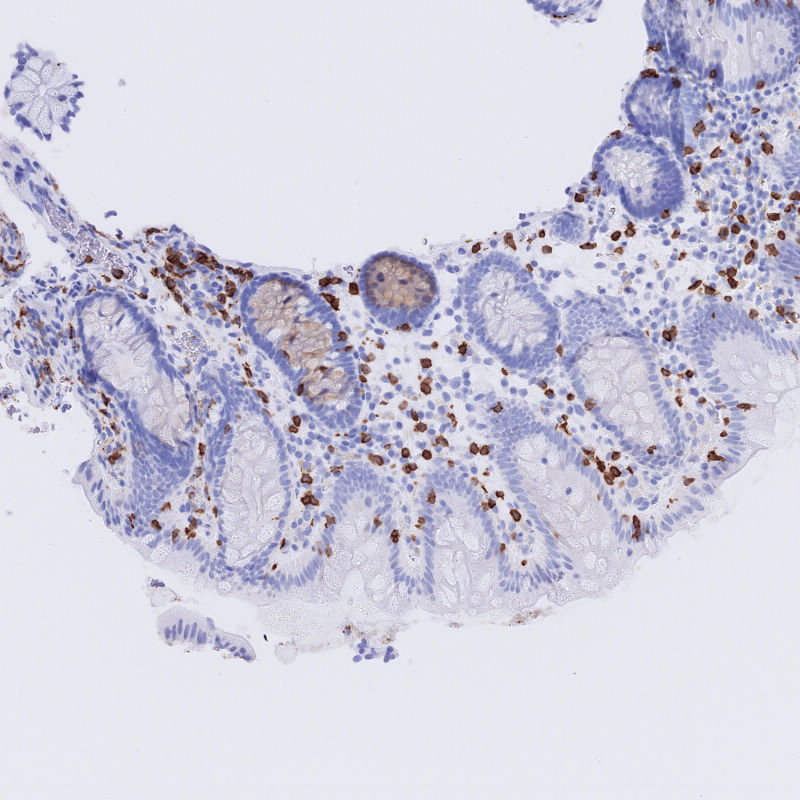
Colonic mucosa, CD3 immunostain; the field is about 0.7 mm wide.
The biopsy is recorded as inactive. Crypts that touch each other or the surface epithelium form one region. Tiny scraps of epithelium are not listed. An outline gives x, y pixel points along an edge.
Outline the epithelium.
22,45 15,53 15,70 3,91 11,115 20,127 44,140 52,138 55,125 68,132 71,119 79,111 80,83 70,80 51,86 46,70 57,71 60,65 36,48
527,0 544,15 559,20 576,18 584,12 592,0
657,71 645,71 632,83 622,104 631,132 617,131 604,141 589,173 600,193 617,198 639,222 668,220 683,209 688,187 679,161 695,150 705,123 700,91
644,0 649,48 727,94 773,88 799,74 794,0
373,255 359,271 356,287 367,310 390,329 417,329 436,303 439,288 434,273 412,256 393,251
468,267 457,292 480,347 506,369 542,374 554,363 564,327 563,372 585,410 642,468 680,470 689,435 663,381 659,352 614,297 579,290 562,316 517,257 495,250
557,213 551,221 553,232 561,240 576,242 585,230 584,217 570,210 563,210
787,239 775,250 773,265 784,283 799,297 799,238
799,131 789,138 783,152 776,160 784,186 799,195
72,482 82,487 105,526 152,562 156,550 156,565 188,573 195,584 223,596 240,594 276,608 293,597 335,602 349,574 359,571 366,598 391,616 381,634 387,643 406,626 400,616 420,604 441,615 508,610 510,626 547,615 534,607 543,595 558,606 604,595 639,557 655,557 659,542 709,513 706,498 718,497 726,479 767,449 748,432 773,434 776,405 799,388 799,334 777,335 756,310 727,300 698,300 685,313 679,332 683,350 722,422 701,466 659,515 622,512 589,451 528,405 500,401 487,413 493,463 515,506 540,535 540,556 512,560 497,530 493,502 477,479 454,465 437,463 423,473 414,499 414,531 407,534 393,479 355,462 335,476 318,536 303,543 309,554 281,564 275,554 285,542 296,485 289,444 273,413 244,382 213,364 194,387 170,360 154,319 124,292 106,287 75,304 83,377 113,401 127,423 129,479 114,490 88,459; excluding 201,431 204,433 203,478 212,503 211,510 216,526 216,539 213,543 207,542 195,532 186,530 168,519 172,510 171,498 189,478 196,463 198,436; excluding 768,361 770,359 775,360 780,364 782,369 784,368 783,363 787,363 795,374 796,384 789,387 785,382 785,387 782,390 773,389 768,382 773,375 769,370
261,276 241,295 245,331 323,425 347,429 361,415 363,389 336,312 301,280
159,628 161,636 168,644 178,642 191,644 195,647 211,644 215,650 225,649 233,658 250,662 254,657 252,652 243,645 219,632 210,618 200,622 194,619 186,619 182,616 172,616
346,618 341,625 343,633 347,637 351,639 357,639 359,641 358,645 359,652 363,653 369,650 371,647 371,639 376,637 379,632 376,625 380,621 379,620 376,622 365,621 359,622 355,625 348,618
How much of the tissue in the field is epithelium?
About 60%.